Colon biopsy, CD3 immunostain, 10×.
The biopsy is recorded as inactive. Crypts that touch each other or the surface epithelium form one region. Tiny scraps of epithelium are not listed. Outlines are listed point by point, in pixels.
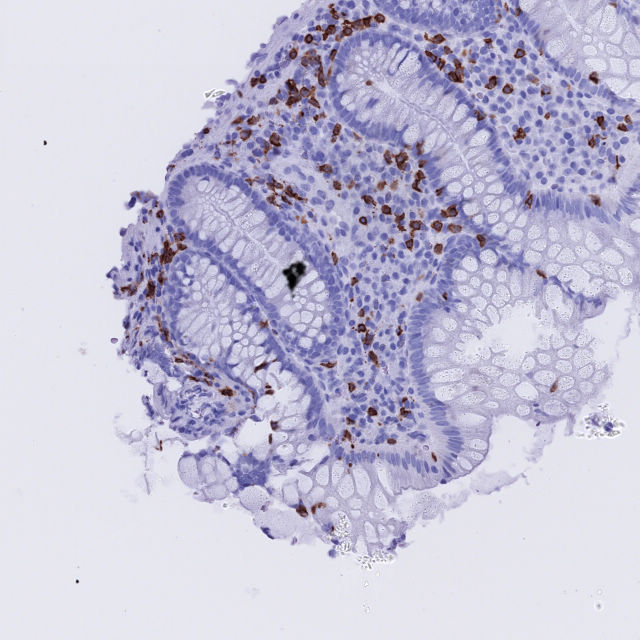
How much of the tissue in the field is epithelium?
About 55%.
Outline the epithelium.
371,29 344,39 326,85 335,114 366,140 407,151 465,231 448,244 406,327 431,443 344,444 315,378 284,349 318,360 340,342 349,310 337,269 315,232 208,162 176,171 165,190 169,220 189,246 170,270 164,307 176,345 243,391 252,420 270,429 262,447 235,459 216,446 185,451 181,481 233,497 252,515 277,500 337,542 348,540 353,552 361,540 369,555 404,548 415,525 385,508 396,511 407,491 474,472 488,459 500,418 537,428 565,420 571,435 582,407 601,395 600,370 584,375 578,363 593,352 583,324 621,290 639,292 639,231 631,226 639,220 639,159 612,195 536,188 464,88 414,42; excluding 558,332 557,336 552,334 548,338 545,346 537,347 526,354 521,363 514,368 507,364 504,349 495,351 493,347 489,347 476,354 478,360 474,362 471,361 470,355 464,355 465,344 470,339 481,340 483,330 493,325 494,316 496,315 497,320 501,321 504,310 517,304 532,303 535,316 549,321
371,0 388,18 429,33 471,37 501,22 499,0
507,0 557,75 639,120 639,99 622,95 639,83 639,0